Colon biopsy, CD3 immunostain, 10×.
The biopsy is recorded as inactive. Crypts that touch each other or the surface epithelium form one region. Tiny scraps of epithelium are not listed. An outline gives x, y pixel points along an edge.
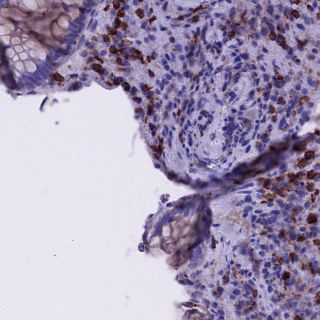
Epithelium:
3,82 12,90 35,93 76,50 89,15 103,0 0,0
198,197 176,203 144,236 149,250 165,255 179,270 197,265 204,258 211,237 211,214 207,203
Epithelium makes up about 15% of the tissue, in 2 regions, 1 cut by the border.